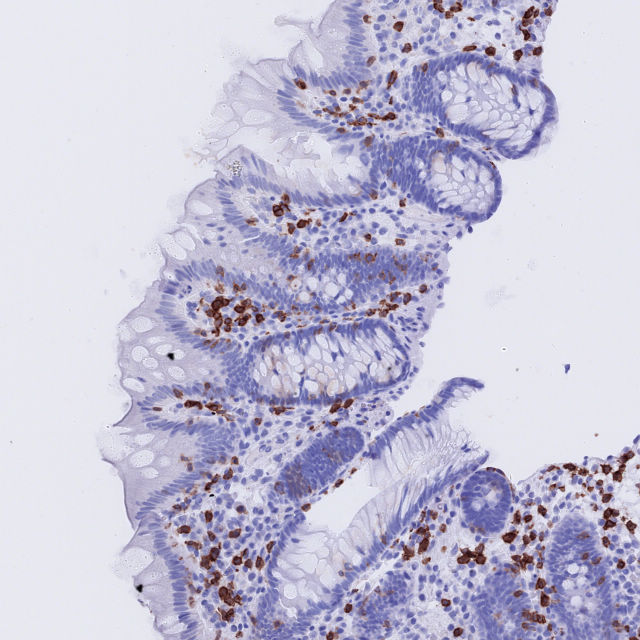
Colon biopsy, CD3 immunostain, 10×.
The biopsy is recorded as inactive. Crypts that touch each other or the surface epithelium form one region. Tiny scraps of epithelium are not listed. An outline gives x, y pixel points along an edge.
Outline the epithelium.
376,0 333,0 319,21 279,16 277,26 294,25 304,38 286,57 245,58 214,108 228,118 204,146 216,175 184,197 169,232 177,243 178,234 189,236 194,247 181,246 183,259 161,250 158,277 118,325 118,381 129,400 114,427 128,429 119,435 129,452 108,461 133,530 125,549 151,559 132,583 162,639 230,639 211,633 196,608 193,571 166,510 225,464 237,440 227,425 173,418 165,408 241,394 270,407 334,407 395,386 412,366 409,348 380,319 279,332 245,348 194,326 183,301 213,286 292,314 328,314 444,273 429,254 387,245 313,252 267,228 240,198 360,206 386,180 432,212 469,223 487,220 500,204 496,166 470,149 420,135 362,136 311,113 311,93 350,94 370,82; excluding 285,167 289,167 294,159 311,160 313,164 320,159 320,155 312,149 307,151 303,144 308,140 312,133 320,135 325,141 333,146 331,154 333,157 338,157 341,164 346,164 346,159 350,156 355,157 360,163 359,166 356,166 358,170 356,174 348,172 343,178 339,178 336,173 330,169 325,175 325,186 319,182 318,177 309,168 306,168 301,172 295,171 292,174 293,177 291,178 288,176; excluding 230,138 243,128 251,127 257,132 262,128 268,129 270,140 279,141 277,163 282,164 283,172 279,174 271,163 242,144 233,146 229,142
413,69 410,102 417,111 507,159 530,155 557,121 555,96 539,77 461,52
483,382 468,376 450,379 428,404 406,414 375,439 366,459 369,477 380,491 338,536 312,527 302,512 284,524 272,546 265,570 267,587 256,603 245,639 296,639 321,615 342,603 426,505 466,474 469,477 460,497 466,520 483,534 503,529 512,507 507,478 496,470 482,469 486,457 470,457 466,443 453,450 448,447 453,429 447,410 472,392 481,391; excluding 323,534 326,540 323,542 322,546 327,550 327,552 325,555 321,555 317,550 314,553 317,559 323,563 323,568 321,570 315,570 309,572 295,559 295,557 302,555 306,552 305,551 306,547 303,544 309,537 313,535
360,431 343,427 313,440 268,487 268,504 297,503 325,487 362,451 364,438
408,574 401,571 390,572 371,593 356,604 352,629 359,639 383,639 391,631 395,617 413,595
498,568 487,577 474,604 483,639 536,639 539,626 520,576 506,567
569,515 554,530 546,550 554,612 567,639 625,639 595,527 582,515
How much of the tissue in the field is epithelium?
About 60%.